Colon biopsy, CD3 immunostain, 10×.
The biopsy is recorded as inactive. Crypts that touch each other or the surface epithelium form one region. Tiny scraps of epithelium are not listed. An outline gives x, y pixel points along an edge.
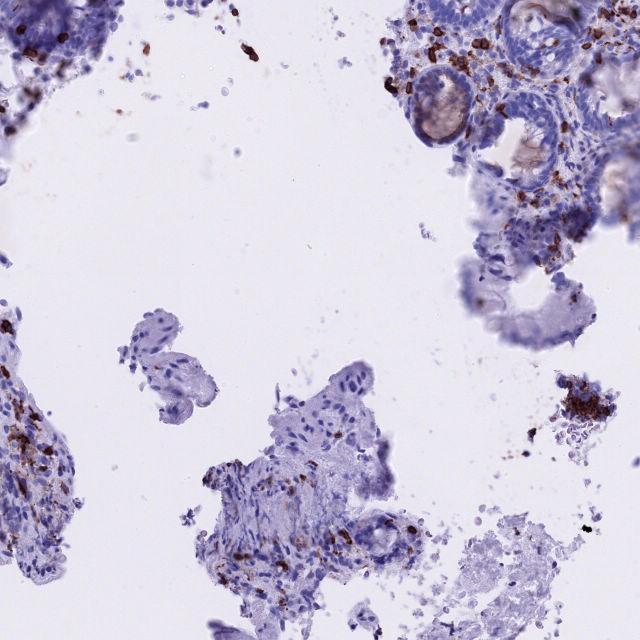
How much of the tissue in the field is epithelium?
About 25%.
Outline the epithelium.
0,0 12,38 24,51 80,55 105,41 109,0
434,66 418,81 410,104 417,136 427,145 442,146 456,140 467,129 473,90 465,77 455,70
426,0 431,15 435,20 458,29 470,29 477,26 493,14 501,1
521,93 497,108 483,135 486,142 494,144 504,133 507,121 524,121 524,134 511,159 510,182 518,189 535,191 556,173 560,136 547,103 534,93
511,0 501,21 509,57 533,76 566,73 597,0
639,50 598,55 579,77 575,103 583,124 594,134 620,133 639,126
478,234 473,245 476,256 469,256 461,266 460,297 502,341 534,350 567,342 572,345 594,323 596,306 580,283 562,271 552,275 553,291 540,311 513,312 508,304 512,279 527,272 529,261 497,234
637,144 623,143 597,160 584,183 584,203 593,218 606,224 625,219 629,209 639,202
362,518 354,528 353,537 374,561 385,565 405,557 409,543 398,523 383,515